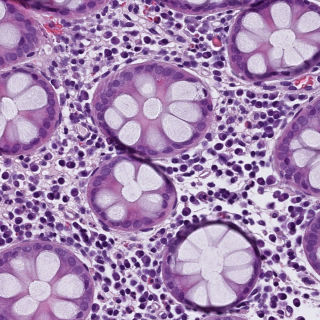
Colonic mucosa, H&E; the field is about 0.3 mm wide.
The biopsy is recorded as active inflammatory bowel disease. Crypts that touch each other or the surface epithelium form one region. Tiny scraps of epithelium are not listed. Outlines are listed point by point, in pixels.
Epithelium:
108,0 0,0 0,107 5,98 15,101 31,91 38,91 42,100 5,120 0,156 35,150 49,139 59,122 57,96 41,75 25,68 0,72 25,59 40,45 40,27 29,12 70,19 90,14
170,64 132,65 94,94 97,125 119,153 88,187 89,205 108,228 140,232 166,219 177,192 156,161 194,146 212,122 207,85; excluding 116,168 129,163 133,167 133,176 136,178 139,176 141,167 147,166 161,178 162,182 155,189 143,190 137,199 130,201 123,195 124,185 116,177
155,0 172,9 193,15 241,8 253,0
238,16 228,52 235,71 248,81 292,79 319,61 319,6 262,0; excluding 278,31 291,31 294,34 295,39 292,48 302,59 300,64 290,65 286,63 282,56 278,58 273,57 275,48 271,42 271,36
319,99 290,124 274,150 274,165 283,181 318,197
0,253 0,319 86,319 95,288 72,252 56,243 28,241
221,218 187,225 163,256 165,285 179,302 199,313 219,313 238,306 248,297 263,269 255,237; excluding 201,229 204,231 210,228 222,229 219,235 208,239 208,246 212,249 218,248 230,234 238,236 245,243 244,246 235,248 232,252 235,255 239,253 245,254 247,260 240,265 225,264 219,273 225,288 233,296 228,304 215,304 210,280 201,270 187,271 186,266 191,263 191,260 179,256 181,247 184,244 190,244 191,236
319,214 311,223 304,237 305,255 319,275
Epithelium makes up about 45% of the tissue, in 8 regions, 6 cut by the border.